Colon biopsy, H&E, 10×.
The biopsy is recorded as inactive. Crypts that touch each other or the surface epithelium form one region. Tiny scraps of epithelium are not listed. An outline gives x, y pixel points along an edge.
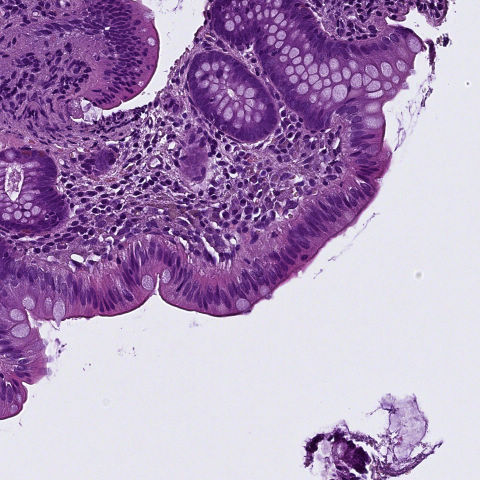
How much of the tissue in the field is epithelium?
About 50%.
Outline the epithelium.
(423, 40) (404, 26) (390, 26) (363, 42) (332, 39) (303, 0) (217, 0) (210, 10) (216, 33) (239, 48) (251, 47) (306, 126) (330, 131) (339, 140) (343, 178) (305, 202) (263, 244) (245, 248) (227, 269) (198, 265) (156, 235) (141, 238) (97, 269) (34, 260) (0, 236) (0, 421) (21, 412) (27, 386) (47, 373) (38, 323) (115, 317) (154, 295) (189, 312) (217, 318) (245, 315) (354, 226) (377, 196) (392, 158) (383, 107) (404, 88) (424, 50)
(72, 0) (70, 26) (86, 39) (86, 51) (96, 64) (86, 108) (116, 108) (139, 95) (157, 69) (160, 38) (153, 15) (138, 0)
(197, 54) (190, 63) (187, 84) (204, 117) (241, 142) (251, 144) (266, 138) (275, 129) (279, 116) (265, 86) (228, 53)
(1, 148) (0, 226) (28, 236) (58, 229) (69, 208) (58, 190) (58, 168) (52, 157) (25, 144)
(117, 155) (110, 150) (96, 153) (82, 164) (81, 171) (89, 178) (101, 177) (115, 167) (118, 162)
(190, 138) (181, 159) (182, 172) (187, 178) (198, 181) (206, 176) (208, 168) (207, 151) (202, 141) (197, 138)
(306, 442) (304, 464) (307, 467) (314, 462) (315, 453) (321, 442) (327, 441) (331, 445) (331, 455) (336, 470) (329, 479) (361, 479) (368, 471) (368, 465) (372, 460) (361, 446) (358, 447) (348, 440) (339, 428) (328, 433) (316, 434)